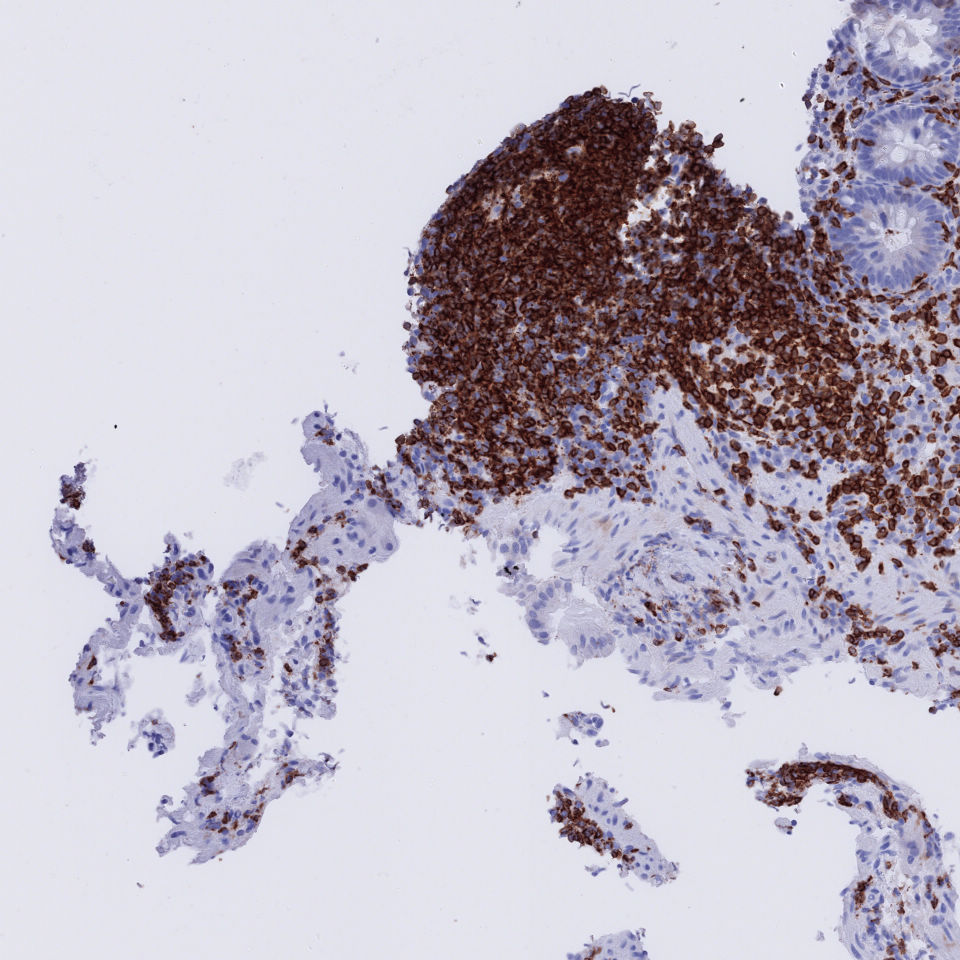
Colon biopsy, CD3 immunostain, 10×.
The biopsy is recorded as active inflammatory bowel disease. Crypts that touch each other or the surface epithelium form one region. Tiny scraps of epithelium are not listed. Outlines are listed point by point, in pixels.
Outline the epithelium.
(841, 28) (861, 59) (898, 85) (930, 83) (959, 57) (959, 0) (855, 0) (853, 15)
(856, 133) (859, 166) (877, 181) (939, 187) (959, 165) (959, 131) (932, 108) (893, 109)
(846, 190) (830, 218) (834, 258) (862, 285) (906, 291) (939, 269) (950, 228) (936, 200) (872, 184)
(487, 531) (485, 536) (489, 549) (509, 562) (501, 573) (508, 580) (507, 591) (516, 597) (525, 609) (526, 622) (535, 639) (541, 645) (547, 646) (556, 631) (553, 614) (571, 603) (575, 579) (558, 577) (537, 584) (515, 569) (514, 564) (528, 558) (532, 547) (539, 540) (538, 523) (528, 524) (522, 521)
(561, 631) (562, 638) (571, 653) (580, 659) (593, 659) (608, 655) (622, 635) (619, 628) (610, 629) (589, 620) (583, 623) (576, 623) (568, 630)
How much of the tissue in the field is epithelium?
About 10%.